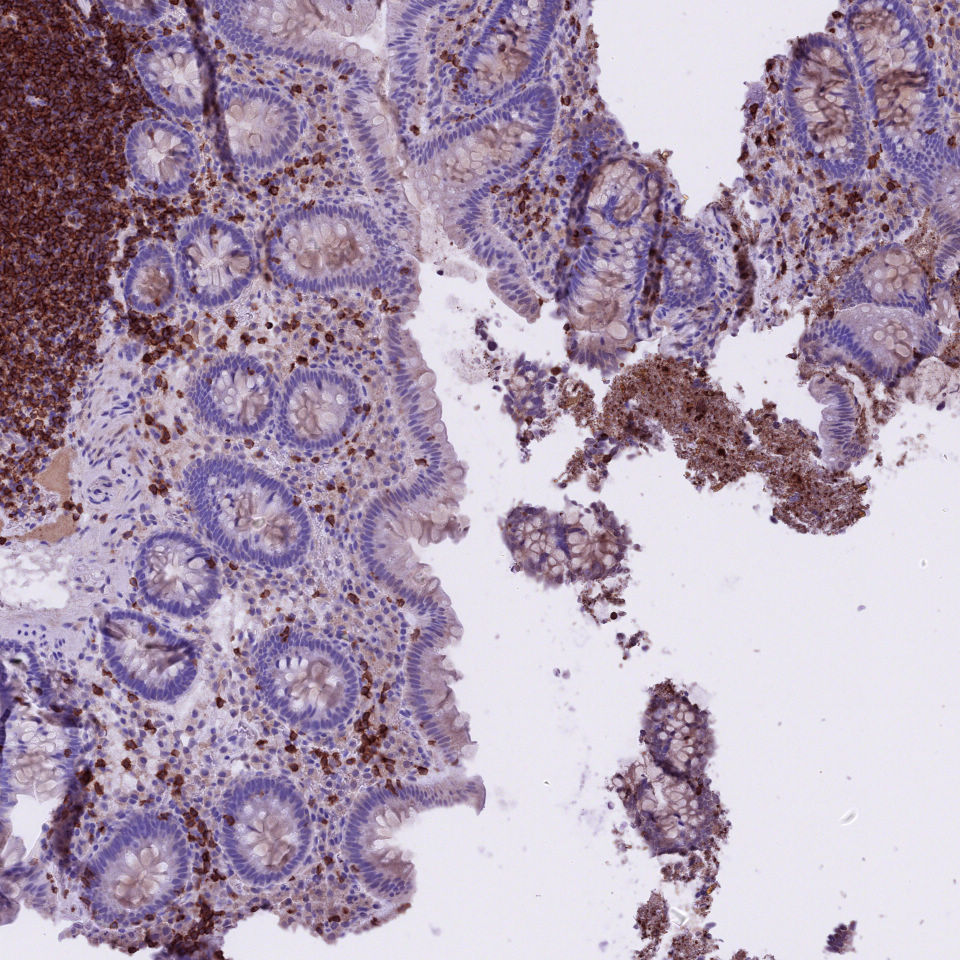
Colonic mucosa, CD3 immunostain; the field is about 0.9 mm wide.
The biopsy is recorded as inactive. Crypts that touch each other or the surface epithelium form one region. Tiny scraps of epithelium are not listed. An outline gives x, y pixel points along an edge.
Epithelium makes up about 45% of the tissue, in 22 regions, 6 cut by the border.
Epithelium:
101,0 112,17 128,25 153,23 169,8 168,0
136,124 126,139 126,159 134,178 157,195 184,191 199,168 193,138 169,123 145,120
143,48 137,68 155,102 180,118 208,118 222,163 270,169 300,139 300,115 289,100 262,87 220,91 215,60 191,37 160,38
206,0 216,28 237,49 339,79 343,118 377,201 375,209 310,201 281,215 264,243 268,270 294,294 367,292 380,298 387,312 382,339 391,404 416,468 365,508 357,527 357,558 369,578 415,618 405,657 405,700 449,773 429,783 387,782 368,789 348,816 342,848 375,897 406,903 415,891 415,868 389,843 417,814 470,803 479,811 485,802 480,779 466,775 473,741 450,686 446,649 461,638 463,626 411,544 436,544 455,531 458,522 450,516 463,498 467,476 442,419 437,375 406,326 420,306 423,213 430,208 449,240 488,271 491,291 508,308 536,322 544,300 516,250 490,224 489,211 501,187 551,139 558,99 540,83 475,120 424,133 419,120 427,100 425,31 437,8 454,0
564,0 499,2 455,79 458,102 492,104 529,81 549,48
591,116 578,127 561,161 563,176 579,199 581,246 557,293 555,315 564,321 568,358 607,377 640,340 638,301 656,245 661,244 661,300 673,309 704,302 713,290 716,266 700,232 668,222 671,183 665,170 615,154 617,123
854,0 846,17 852,55 823,34 792,52 785,86 791,135 817,183 860,174 867,139 856,64 886,156 911,179 921,230 877,246 833,283 831,307 813,316 798,350 808,362 845,365 893,391 959,328 951,284 959,262 959,139 948,131 936,63 903,0
243,231 216,216 198,217 179,229 178,273 169,251 151,245 133,260 123,291 132,306 146,313 169,305 178,284 199,306 223,309 244,293 256,276 258,262
192,368 179,385 179,397 198,424 233,438 263,430 277,394 277,381 268,366 255,357 232,353
289,372 282,384 278,418 283,438 305,451 323,451 345,440 362,410 357,384 329,369
519,360 507,383 508,410 518,423 541,421 546,414 549,373 535,362
822,373 810,380 809,391 823,406 819,432 826,466 822,472 834,479 869,456 869,427 850,384 839,376
186,465 180,479 185,508 221,554 239,565 288,570 308,556 315,523 284,481 224,453
504,522 502,537 516,565 548,586 612,577 629,546 626,530 608,512 594,528 578,513 563,515 533,506 513,509
8,638 0,640 0,927 12,924 22,906 44,920 53,920 60,910 46,864 13,833 10,813 17,796 40,803 70,800 85,765 77,701 36,650
100,623 102,651 118,680 148,701 182,703 198,677 195,646 140,613 117,609
156,532 136,558 135,575 145,600 178,619 191,619 209,610 220,596 220,569 212,553 181,530
266,630 248,653 248,674 269,708 305,734 344,725 362,695 359,671 346,653 294,626
666,689 648,704 642,722 647,760 631,768 621,802 653,851 687,854 706,846 717,830 719,815 705,784 716,744 700,709
167,815 132,816 94,854 84,869 79,897 93,920 112,928 150,920 182,894 190,879 191,850
276,775 240,779 222,802 222,843 237,873 253,885 280,883 296,872 312,842 303,796
224,940 203,939 167,953 158,953 153,959 225,959 222,949